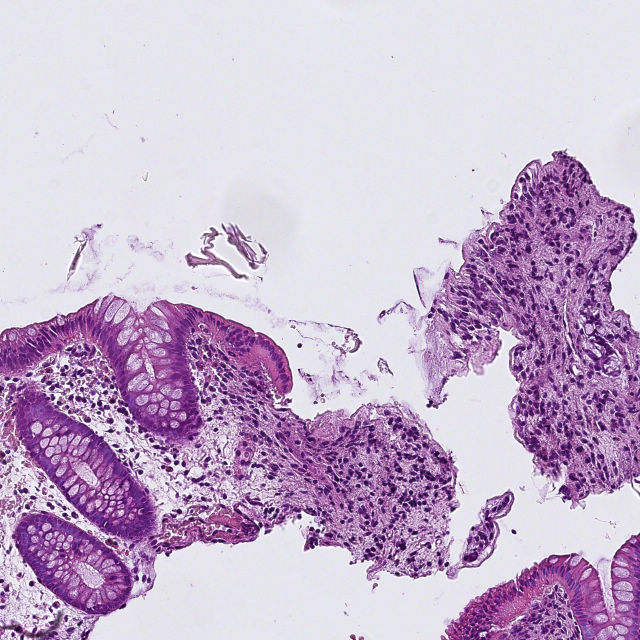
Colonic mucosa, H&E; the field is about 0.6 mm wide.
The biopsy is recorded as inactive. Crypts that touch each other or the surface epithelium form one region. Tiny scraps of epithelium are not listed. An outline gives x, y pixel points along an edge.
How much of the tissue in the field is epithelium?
About 25%.
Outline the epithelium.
0,336 0,375 22,375 74,341 93,342 110,362 135,420 171,442 190,439 203,422 187,354 193,333 209,335 236,361 267,376 278,392 290,392 294,384 289,361 273,340 186,303 163,300 142,312 130,307 119,318 126,302 105,297
18,397 13,410 18,434 65,499 108,534 128,541 149,536 158,521 154,504 109,445 30,388
19,522 14,538 22,558 59,599 92,616 108,615 129,599 132,574 96,537 48,512
639,534 613,557 609,601 599,572 576,554 551,555 472,602 441,639 498,639 532,601 557,587 569,596 583,639 639,639